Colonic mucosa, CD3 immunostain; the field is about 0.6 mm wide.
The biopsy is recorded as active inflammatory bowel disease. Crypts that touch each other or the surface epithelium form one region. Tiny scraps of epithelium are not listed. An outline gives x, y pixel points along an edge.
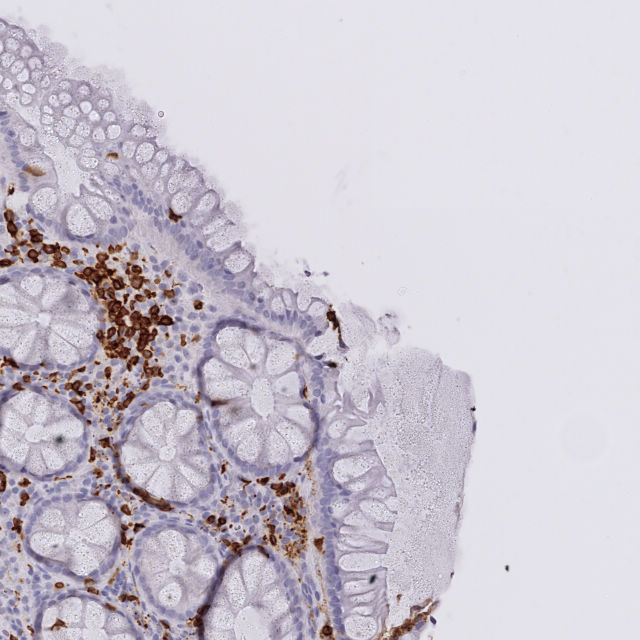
Epithelium:
(0, 16) (0, 159) (30, 221) (85, 248) (140, 239) (240, 305) (202, 341) (193, 399) (181, 390) (137, 398) (112, 447) (116, 480) (144, 508) (175, 512) (218, 491) (214, 441) (254, 478) (283, 479) (312, 462) (335, 635) (395, 639) (385, 560) (401, 508) (370, 425) (389, 400) (378, 369) (343, 377) (349, 345) (332, 304) (309, 286) (279, 286) (256, 264) (242, 209) (163, 142) (147, 102) (117, 102) (70, 71) (64, 45)
(0, 394) (0, 471) (38, 484) (80, 471) (89, 459) (93, 437) (87, 413) (38, 382) (17, 382)
(68, 269) (25, 265) (0, 276) (0, 361) (28, 374) (65, 374) (100, 356) (107, 312) (88, 284)
(44, 498) (31, 510) (23, 530) (27, 556) (56, 577) (81, 585) (100, 583) (117, 567) (130, 533) (117, 501) (89, 486)
(31, 621) (33, 639) (84, 639) (77, 632) (86, 628) (87, 611) (94, 606) (103, 616) (101, 630) (106, 639) (144, 639) (127, 611) (106, 599) (74, 589) (43, 600)
(140, 531) (131, 575) (161, 617) (192, 624) (196, 639) (307, 639) (299, 582) (268, 545) (222, 554) (208, 534) (175, 518)
Epithelium makes up about 65% of the tissue, in 6 regions, 5 cut by the border.